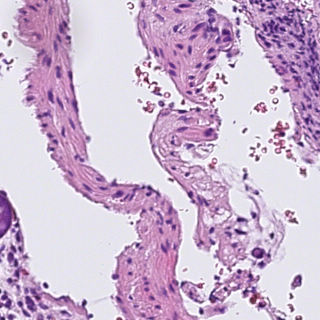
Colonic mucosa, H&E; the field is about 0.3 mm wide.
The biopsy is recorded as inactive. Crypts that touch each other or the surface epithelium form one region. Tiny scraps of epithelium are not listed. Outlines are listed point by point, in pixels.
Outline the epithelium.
(1, 192) (0, 192) (0, 240) (11, 227) (15, 214) (11, 203)
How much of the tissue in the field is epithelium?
Under 5%.